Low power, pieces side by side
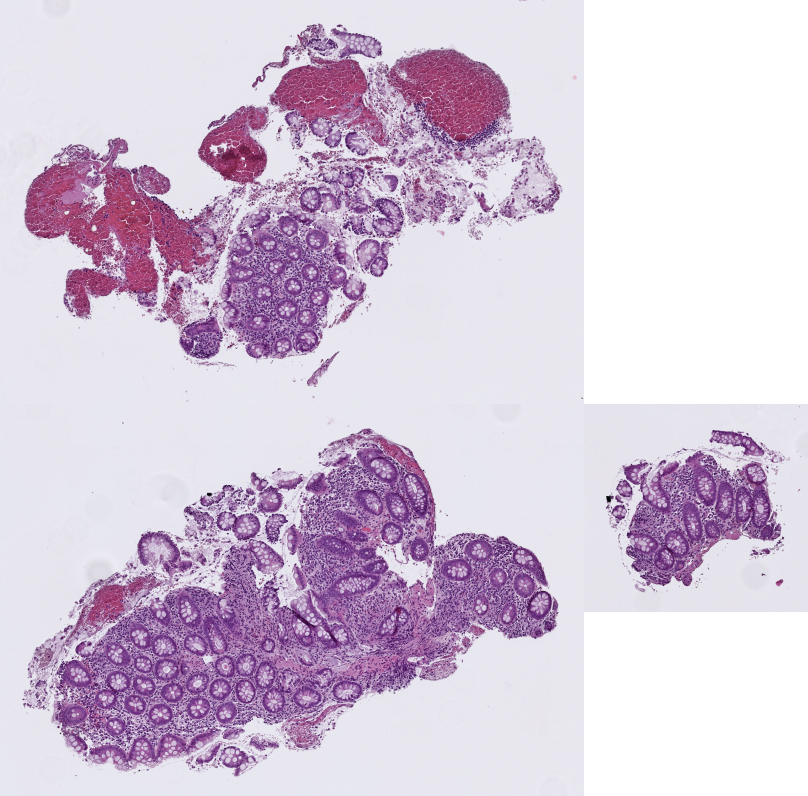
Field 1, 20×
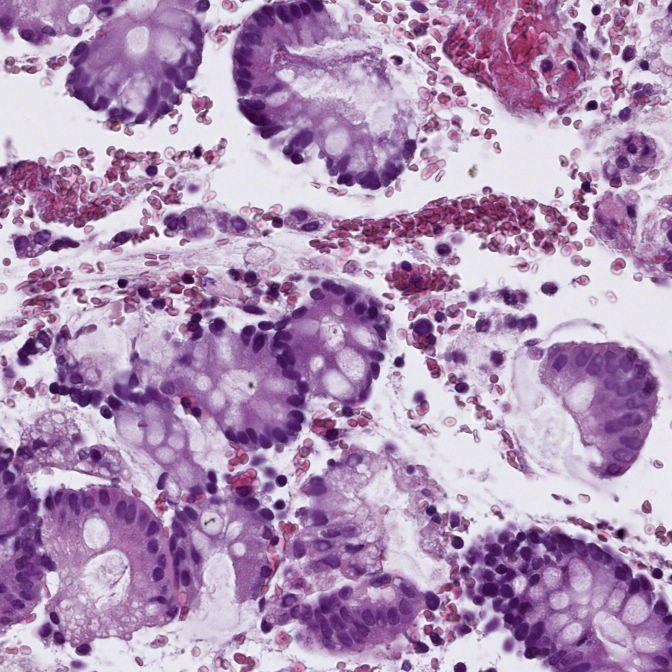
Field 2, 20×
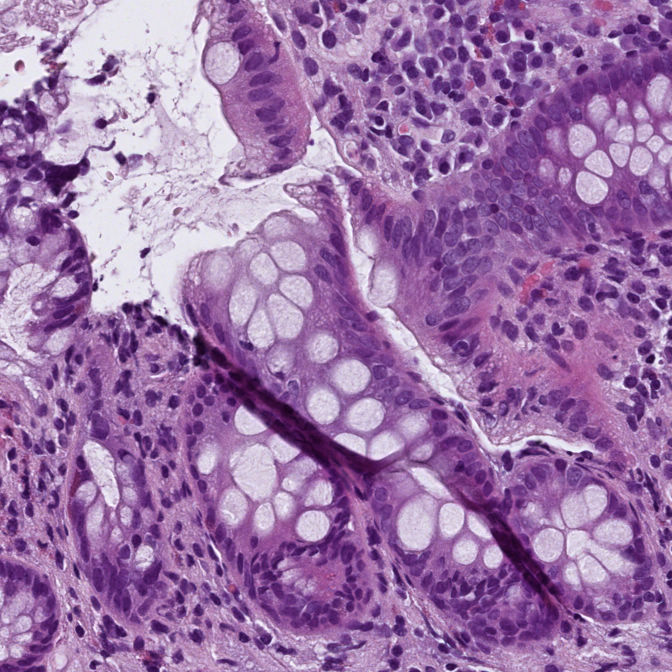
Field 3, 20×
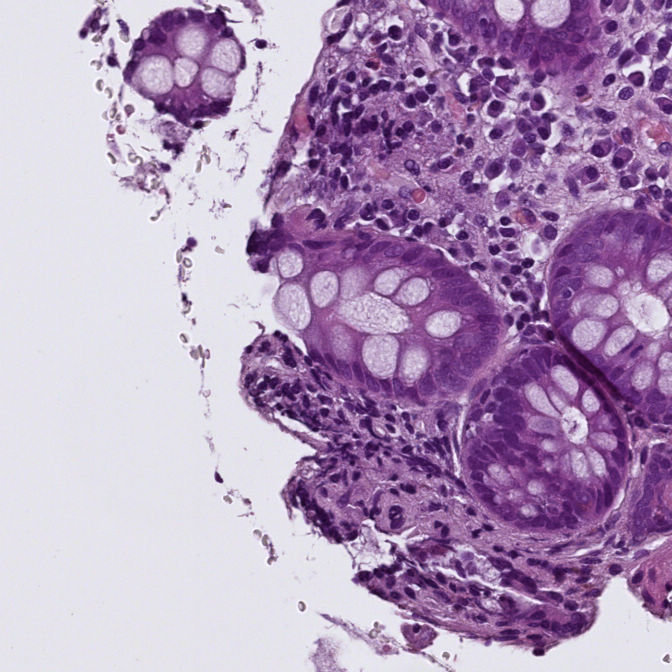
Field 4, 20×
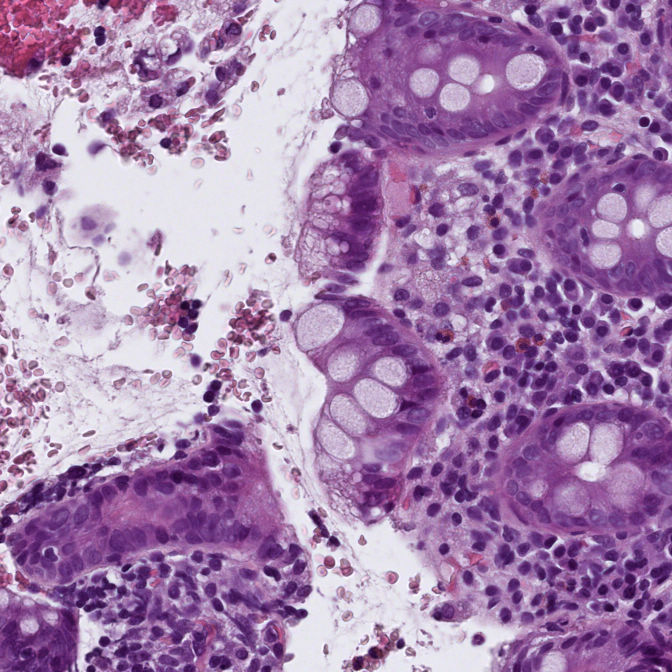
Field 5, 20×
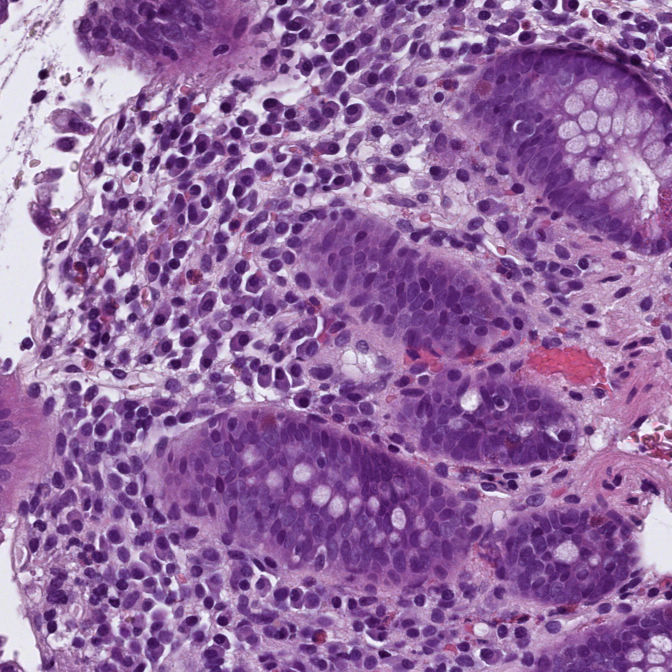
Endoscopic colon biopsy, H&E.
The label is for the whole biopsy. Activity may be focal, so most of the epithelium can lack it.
Colonic mucosa without active inflammation.